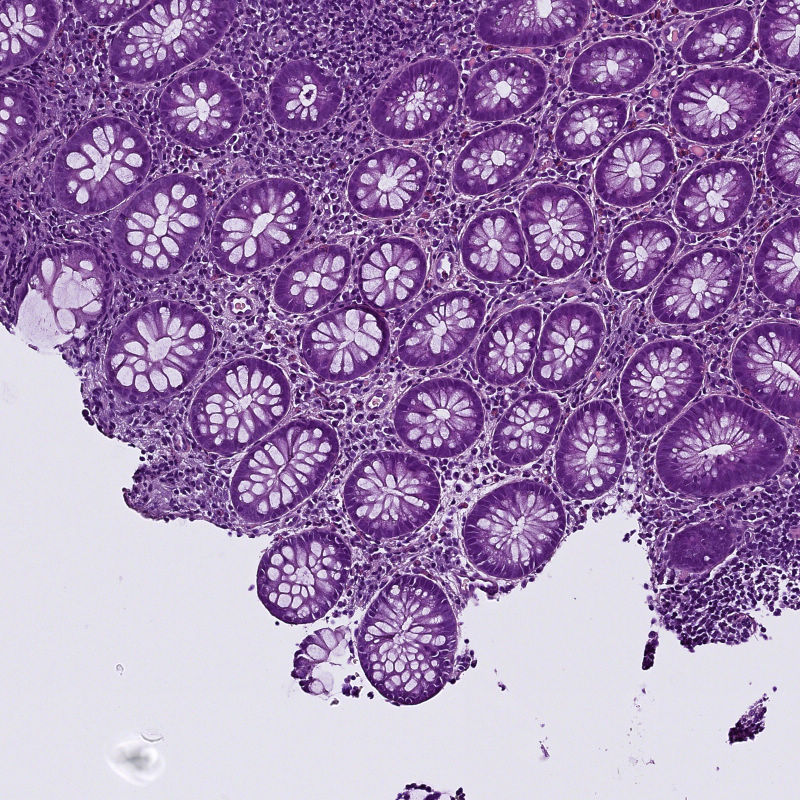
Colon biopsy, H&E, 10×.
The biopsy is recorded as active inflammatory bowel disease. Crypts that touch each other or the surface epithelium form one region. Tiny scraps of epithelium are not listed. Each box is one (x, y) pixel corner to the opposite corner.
Epithelium:
(0, 81) to (39, 166)
(0, 0) to (59, 71)
(53, 117) to (152, 215)
(73, 0) to (236, 84)
(159, 69) to (244, 149)
(270, 61) to (343, 132)
(372, 59) to (460, 140)
(454, 124) to (534, 196)
(464, 57) to (547, 122)
(477, 0) to (590, 49)
(555, 37) to (676, 208)
(597, 0) to (659, 17)
(671, 68) to (770, 146)
(674, 0) to (738, 13)
(682, 0) to (799, 71)
(765, 107) to (799, 196)
(15, 243) to (114, 333)
(113, 174) to (207, 279)
(211, 178) to (311, 275)
(275, 245) to (353, 315)
(302, 237) to (427, 383)
(348, 148) to (430, 219)
(460, 184) to (595, 282)
(606, 221) to (678, 292)
(653, 247) to (742, 325)
(676, 161) to (754, 233)
(754, 217) to (799, 305)
(104, 300) to (214, 405)
(189, 358) to (340, 524)
(394, 378) to (485, 458)
(398, 291) to (486, 368)
(476, 303) to (604, 390)
(620, 340) to (705, 435)
(732, 323) to (799, 418)
(343, 451) to (441, 540)
(463, 480) to (567, 581)
(492, 393) to (562, 466)
(555, 401) to (628, 500)
(656, 396) to (788, 497)
(256, 529) to (353, 626)
(291, 625) to (351, 695)
(356, 575) to (459, 706)
(667, 522) to (735, 573)
Epithelium makes up about 55% of the tissue, in 43 regions, 10 cut by the border.